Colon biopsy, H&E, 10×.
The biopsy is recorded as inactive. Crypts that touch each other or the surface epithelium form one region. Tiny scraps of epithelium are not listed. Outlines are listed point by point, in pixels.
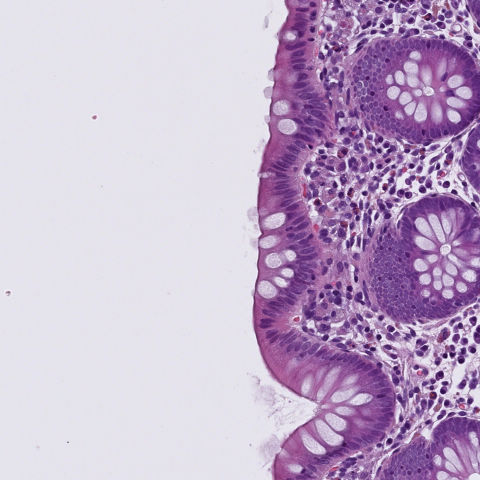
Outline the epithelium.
(285, 0) (287, 18) (277, 35) (269, 141) (259, 170) (252, 321) (272, 376) (317, 405) (315, 415) (283, 442) (273, 463) (273, 479) (322, 479) (341, 459) (386, 436) (397, 400) (378, 363) (336, 350) (293, 325) (301, 301) (317, 289) (328, 269) (302, 198) (301, 170) (340, 121) (334, 118) (317, 74) (316, 22) (323, 0)
(354, 59) (350, 91) (360, 117) (389, 138) (426, 145) (458, 134) (479, 115) (479, 67) (451, 41) (380, 38)
(479, 125) (470, 134) (461, 159) (463, 171) (479, 192)
(460, 199) (432, 195) (414, 203) (369, 250) (366, 279) (393, 320) (441, 320) (479, 296) (479, 217)
(479, 420) (445, 420) (430, 436) (396, 451) (377, 479) (479, 479)
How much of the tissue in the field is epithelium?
About 55%.